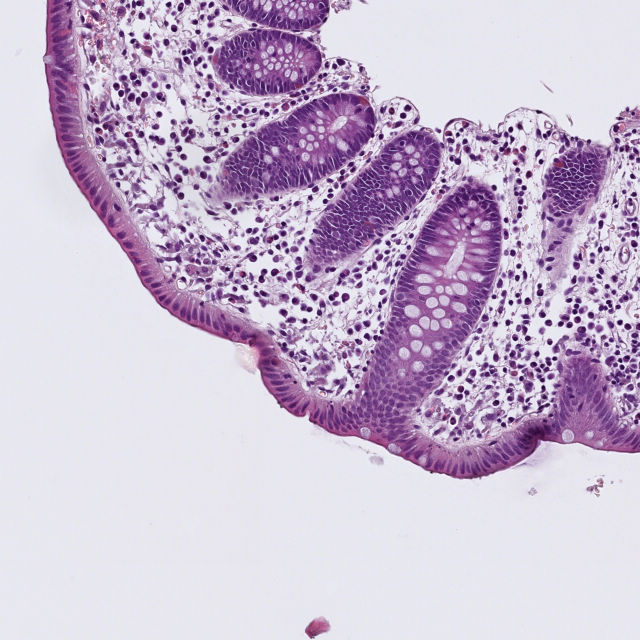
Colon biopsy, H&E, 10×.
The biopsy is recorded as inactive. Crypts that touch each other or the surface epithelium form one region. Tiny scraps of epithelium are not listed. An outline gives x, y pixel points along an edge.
Epithelium makes up about 40% of the tissue, in 5 regions, 2 cut by the border.
Epithelium:
46,0 48,101 71,177 157,303 192,327 245,345 264,386 282,408 334,435 366,440 428,472 460,480 521,464 543,444 639,453 639,424 617,407 601,367 587,355 567,362 558,399 546,415 492,440 450,449 422,431 419,407 441,384 470,336 501,264 501,210 489,187 474,179 450,195 423,225 398,277 370,368 356,391 339,399 306,391 266,334 227,308 182,289 145,240 86,137 76,0
221,0 237,15 269,27 243,32 222,45 213,59 221,80 249,95 271,97 303,87 319,72 323,57 318,47 287,31 321,26 328,18 330,0
371,104 361,96 339,92 269,123 222,165 216,195 229,201 254,200 305,189 329,177 355,158 373,137 378,120
436,138 422,130 399,135 325,209 309,242 309,280 360,256 422,200 441,167
601,145 580,143 556,158 548,169 541,224 548,245 569,247 598,201 609,166